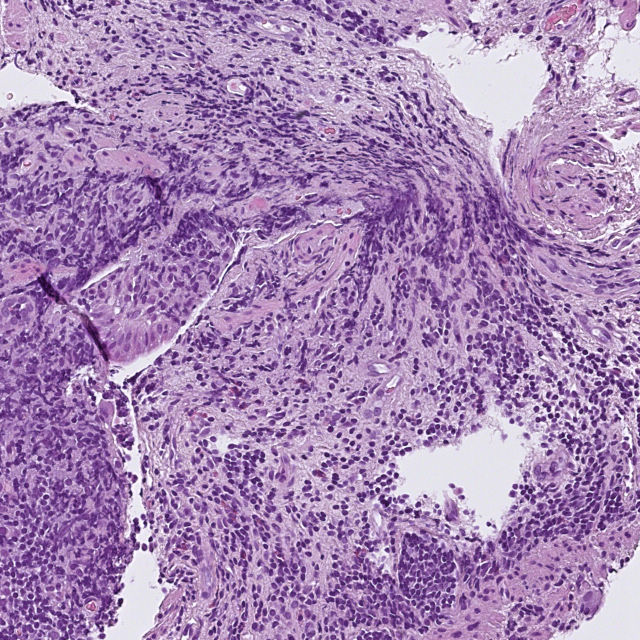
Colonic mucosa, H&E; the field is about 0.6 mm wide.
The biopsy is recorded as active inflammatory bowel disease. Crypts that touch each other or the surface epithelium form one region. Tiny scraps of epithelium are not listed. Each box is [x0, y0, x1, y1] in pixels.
Epithelium:
[86, 305, 179, 365]
Epithelium makes up under 5% of the tissue, in 1 region.